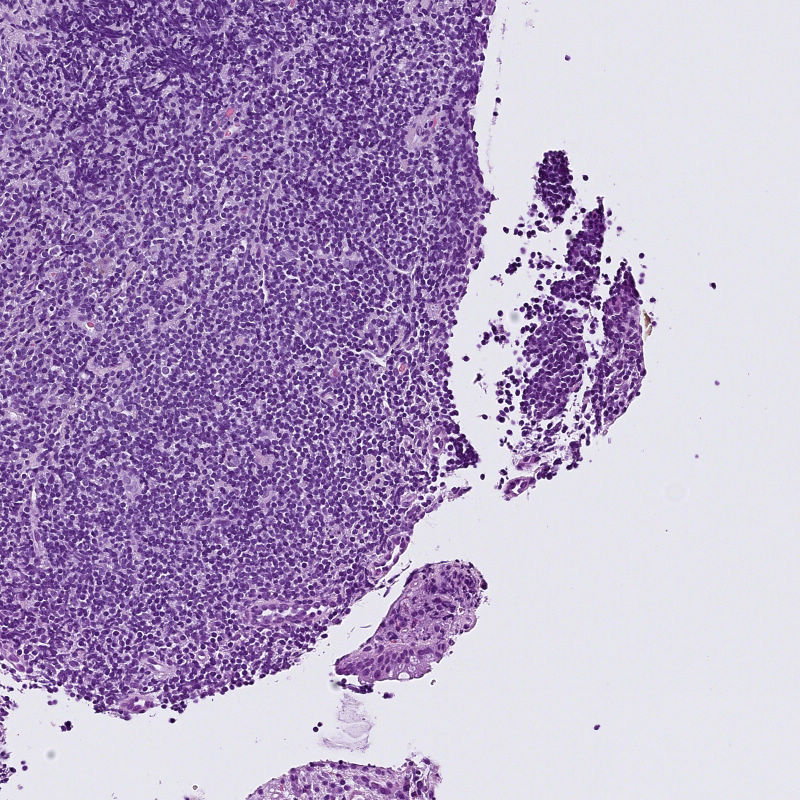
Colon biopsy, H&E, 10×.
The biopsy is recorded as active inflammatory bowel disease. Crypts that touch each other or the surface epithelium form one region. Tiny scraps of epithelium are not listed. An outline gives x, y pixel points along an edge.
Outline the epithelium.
451,645 445,639 435,638 424,646 396,646 363,653 354,651 335,662 335,671 338,675 356,676 366,686 377,681 399,680 403,675 415,679 431,672 431,663 438,663
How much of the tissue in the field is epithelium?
Under 5%.